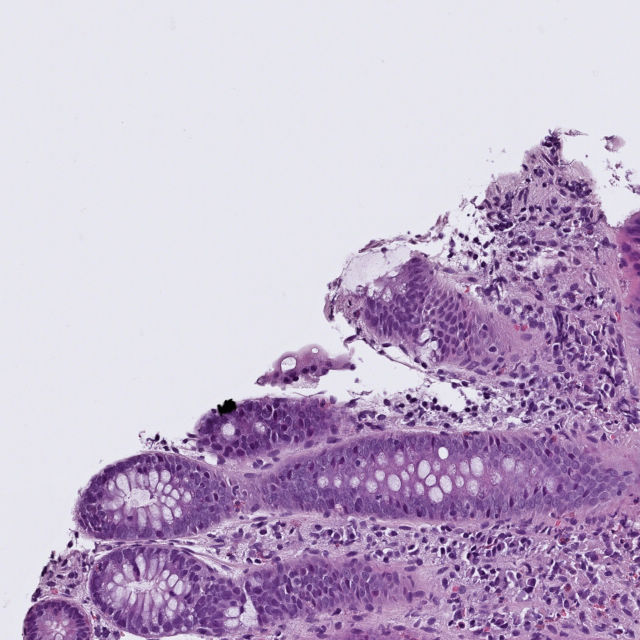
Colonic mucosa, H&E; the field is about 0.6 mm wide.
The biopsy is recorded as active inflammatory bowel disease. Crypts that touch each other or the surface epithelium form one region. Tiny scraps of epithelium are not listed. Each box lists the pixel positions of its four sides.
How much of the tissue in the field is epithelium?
About 45%.
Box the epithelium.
left=351, top=253, right=508, bottom=373
left=616, top=211, right=639, bottom=384
left=256, top=347, right=355, bottom=386
left=75, top=428, right=639, bottom=639
left=197, top=396, right=343, bottom=464
left=24, top=599, right=92, bottom=639
left=324, top=625, right=469, bottom=639